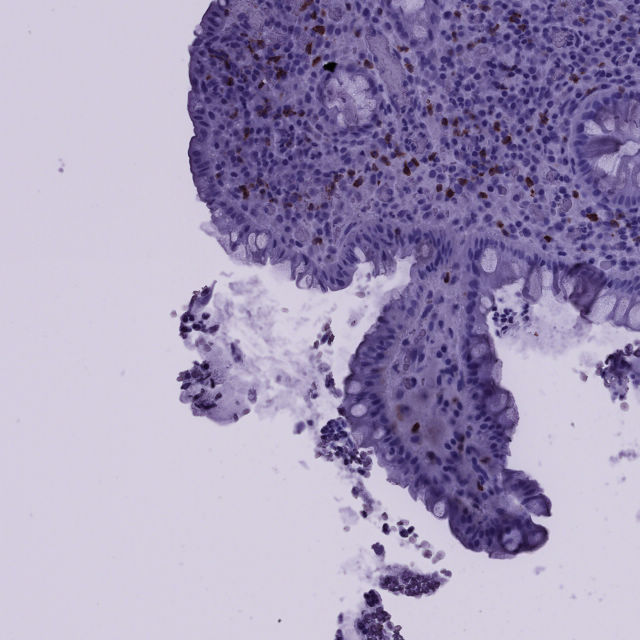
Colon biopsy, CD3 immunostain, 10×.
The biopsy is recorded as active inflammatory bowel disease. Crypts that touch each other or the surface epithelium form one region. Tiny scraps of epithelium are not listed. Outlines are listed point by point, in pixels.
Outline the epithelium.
(215, 0) (189, 50) (186, 111) (192, 178) (220, 245) (237, 262) (270, 266) (299, 289) (324, 293) (349, 287) (363, 265) (390, 275) (403, 265) (404, 279) (381, 305) (343, 381) (341, 412) (351, 434) (394, 482) (447, 522) (467, 551) (506, 561) (539, 549) (549, 531) (535, 520) (551, 518) (553, 503) (536, 481) (508, 467) (519, 415) (501, 383) (489, 316) (514, 287) (530, 305) (566, 303) (583, 320) (639, 332) (639, 268) (604, 272) (498, 234) (381, 219) (357, 225) (326, 264) (296, 251) (246, 215) (218, 177) (216, 130) (201, 86) (204, 43) (233, 18) (239, 0); excluding (446, 271) (460, 281) (459, 349) (471, 421) (500, 476) (497, 504) (487, 513) (471, 506) (411, 443) (387, 397) (399, 344)
(331, 63) (316, 87) (316, 112) (322, 126) (339, 138) (367, 135) (382, 120) (381, 90) (372, 74) (358, 63)
(380, 0) (401, 39) (410, 47) (425, 49) (433, 43) (444, 0)
(620, 88) (585, 104) (575, 121) (572, 151) (577, 180) (591, 197) (639, 207) (639, 91)
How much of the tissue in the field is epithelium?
About 30%.